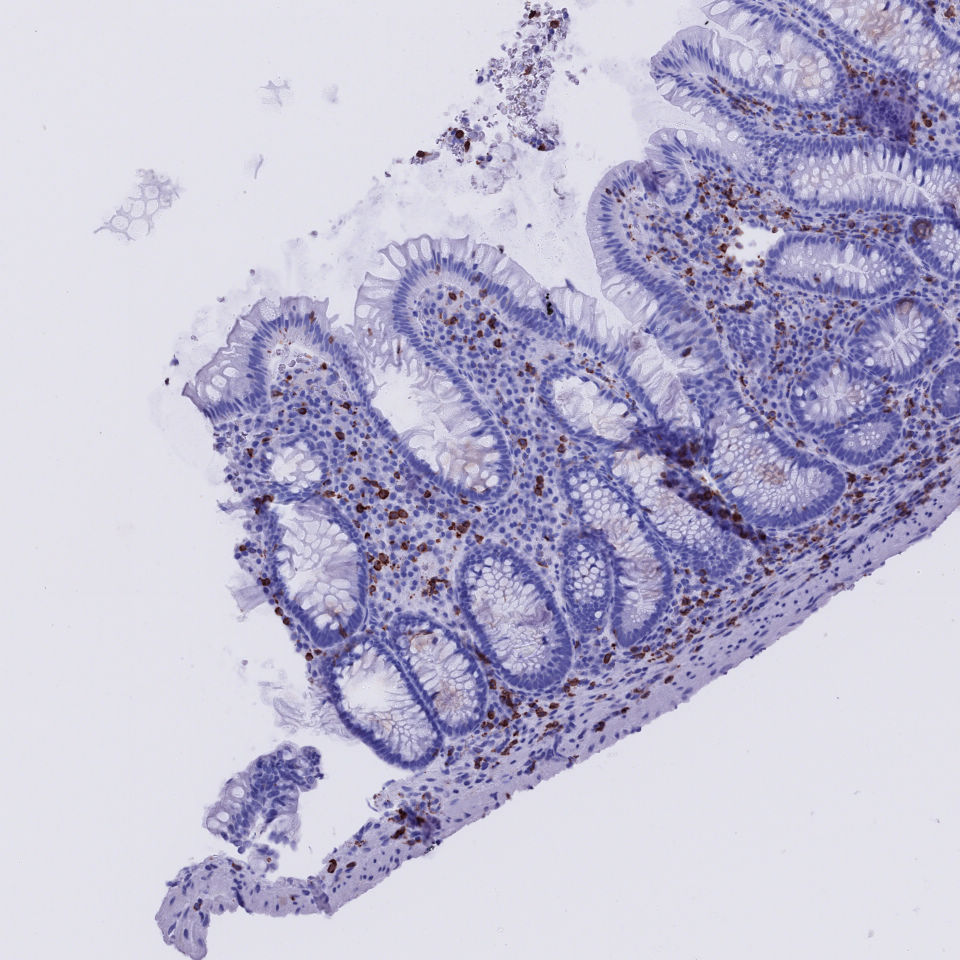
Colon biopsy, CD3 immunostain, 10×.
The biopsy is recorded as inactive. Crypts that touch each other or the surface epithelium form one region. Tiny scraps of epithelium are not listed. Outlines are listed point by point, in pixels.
Epithelium:
(959, 156) (909, 146) (911, 110) (874, 92) (854, 96) (849, 113) (878, 138) (795, 137) (732, 110) (689, 75) (704, 73) (794, 110) (832, 109) (849, 83) (840, 60) (796, 23) (748, 0) (708, 0) (705, 17) (732, 36) (707, 25) (686, 29) (649, 65) (664, 101) (714, 137) (661, 128) (643, 160) (609, 168) (587, 206) (601, 291) (628, 321) (624, 331) (602, 332) (598, 302) (569, 281) (545, 287) (496, 246) (423, 234) (397, 243) (395, 259) (382, 251) (396, 275) (368, 273) (344, 327) (326, 303) (304, 295) (258, 301) (184, 392) (212, 423) (254, 413) (266, 402) (276, 347) (299, 344) (344, 371) (379, 434) (449, 494) (489, 502) (509, 488) (510, 449) (471, 386) (423, 335) (418, 294) (438, 281) (456, 283) (545, 345) (592, 354) (654, 424) (592, 375) (557, 365) (543, 375) (537, 397) (545, 417) (605, 448) (605, 470) (575, 463) (558, 479) (579, 523) (559, 547) (561, 592) (578, 632) (608, 629) (629, 647) (655, 631) (674, 596) (664, 543) (711, 580) (732, 574) (745, 556) (741, 529) (687, 471) (696, 461) (757, 528) (785, 530) (823, 516) (846, 482) (836, 466) (789, 444) (745, 399) (706, 316) (629, 243) (620, 219) (625, 203) (641, 194) (682, 205) (692, 189) (686, 164) (713, 164) (771, 186) (805, 211) (912, 216) (917, 256) (959, 282); excluding (374, 371) (379, 369) (386, 372) (393, 368) (397, 373) (405, 371) (408, 376) (414, 374) (417, 380) (413, 387) (430, 395) (426, 401) (433, 406) (435, 414) (441, 418) (445, 431) (453, 437) (453, 441) (449, 443) (442, 438) (437, 439) (433, 431) (419, 427) (399, 432) (374, 404) (378, 391) (382, 388) (376, 381)
(781, 0) (959, 119) (959, 42) (916, 0)
(765, 273) (776, 283) (855, 301) (899, 290) (916, 274) (907, 254) (839, 235) (790, 234) (770, 248)
(933, 304) (902, 297) (872, 310) (853, 329) (855, 365) (822, 358) (789, 390) (799, 427) (835, 458) (865, 467) (894, 447) (902, 419) (890, 402) (892, 388) (944, 358) (953, 344) (950, 323)
(959, 362) (947, 365) (934, 379) (930, 390) (933, 406) (946, 417) (959, 415)
(300, 433) (261, 452) (255, 493) (234, 507) (243, 512) (246, 527) (265, 537) (274, 597) (315, 643) (330, 647) (363, 621) (367, 553) (359, 532) (327, 490) (325, 449)
(399, 612) (390, 627) (394, 653) (360, 636) (322, 660) (302, 696) (326, 735) (342, 729) (384, 761) (417, 771) (443, 755) (447, 735) (481, 724) (487, 684) (459, 635) (425, 613); excluding (397, 688) (389, 696) (391, 704) (386, 710) (366, 711) (360, 705) (352, 706) (346, 692) (347, 686) (354, 679) (366, 680) (378, 674) (384, 674) (386, 683)
(472, 550) (457, 571) (456, 589) (482, 650) (504, 679) (522, 690) (542, 691) (558, 683) (571, 666) (572, 639) (545, 580) (508, 546)
(319, 752) (286, 744) (262, 756) (224, 786) (204, 819) (207, 830) (241, 845) (267, 805) (263, 827) (269, 841) (294, 849) (300, 842) (300, 797) (323, 778)
Epithelium makes up about 50% of the tissue, in 9 regions, 3 cut by the border.